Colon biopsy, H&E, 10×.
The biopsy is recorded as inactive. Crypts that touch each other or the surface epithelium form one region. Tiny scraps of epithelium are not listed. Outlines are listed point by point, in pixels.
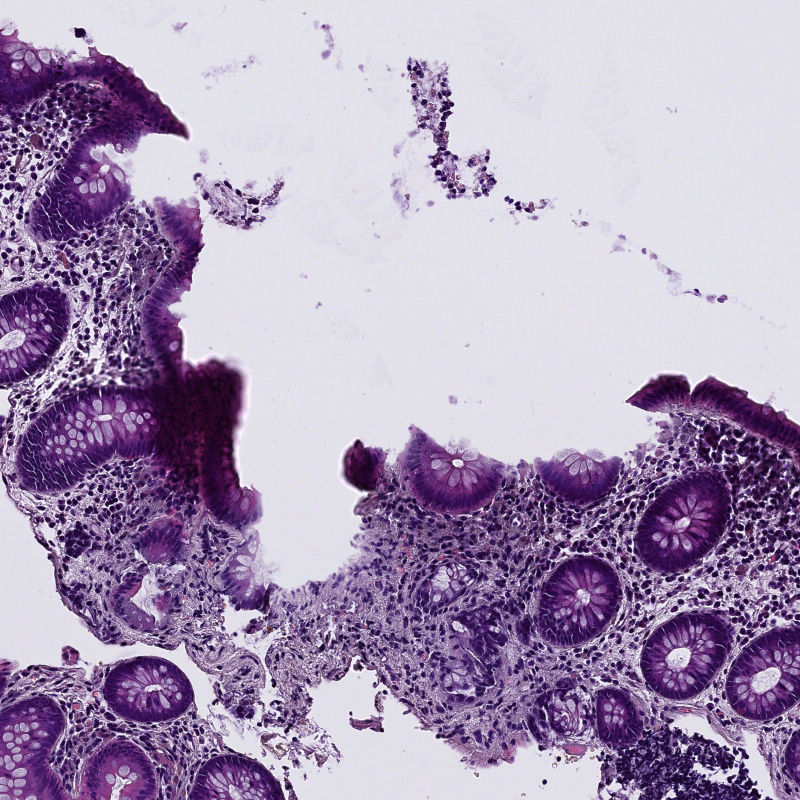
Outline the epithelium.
0,30 1,107 21,108 55,86 73,81 101,83 119,99 115,112 74,144 31,209 29,231 33,238 57,242 108,218 128,200 131,188 127,176 110,158 107,147 120,154 134,148 146,134 179,136 184,128 159,97 116,59 97,53 70,60 22,41 17,31
199,208 182,200 162,199 157,205 175,248 173,262 142,307 144,336 159,377 147,387 90,386 44,411 18,444 15,469 24,489 43,496 68,490 111,459 169,466 183,458 171,421 175,401 202,392 221,372 217,361 191,365 183,358 180,317 170,308 190,288 203,248
61,290 38,284 0,301 0,385 42,374 52,362 72,317 70,301
631,399 635,407 651,413 686,408 727,417 779,445 799,466 799,426 769,405 759,404 742,390 716,379 692,387 686,378 666,373
224,415 210,425 201,448 202,496 217,521 239,531 259,520 262,507 258,495 240,484 232,420
357,440 345,457 345,473 355,485 374,491 387,453 380,448 364,448
399,458 402,475 413,494 426,507 443,514 480,508 495,495 504,475 498,461 454,453 422,431 412,435
538,462 537,469 544,482 569,502 584,504 607,495 623,466 618,457 599,460 585,454
720,475 700,471 681,477 650,506 636,535 638,554 660,572 683,571 716,546 731,511
81,527 68,530 63,537 62,549 68,555 76,557 83,552 90,543 91,537 89,533
176,520 156,521 134,542 136,550 146,561 133,571 126,572 111,594 110,607 114,614 129,628 142,633 163,629 180,612 180,597 168,589 153,597 152,604 159,618 136,602 149,571 149,563 172,567 180,564 190,553 189,536 184,526
254,538 249,538 236,548 219,579 229,601 240,611 264,608 273,593 271,585 258,580 254,569 257,549
469,562 454,556 434,564 416,591 416,605 424,612 434,614 466,595 478,577 478,572
502,605 466,610 449,625 449,652 438,675 440,696 449,705 475,704 500,677 496,658 505,633
602,560 567,560 543,585 533,619 540,638 565,649 605,631 623,594 616,573
710,612 682,613 661,625 645,643 640,667 655,693 686,701 697,697 716,677 731,640 724,622
799,626 762,635 736,659 725,694 738,714 766,722 799,702
0,714 0,799 155,798 158,783 152,764 137,746 123,741 108,744 91,758 78,794 70,793 51,768 51,753 66,720 49,696 26,698
108,675 104,698 120,716 135,722 160,723 177,718 194,698 186,675 161,657 126,660
190,799 285,799 279,782 268,769 252,758 233,754 208,761 199,771
565,678 536,701 535,718 547,729 569,740 584,734 585,703 573,679
607,688 595,698 596,732 603,742 620,749 639,738 643,723 637,706 627,692
793,735 790,742 786,747 784,760 785,769 789,778 799,787 799,730
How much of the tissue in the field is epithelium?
About 35%.